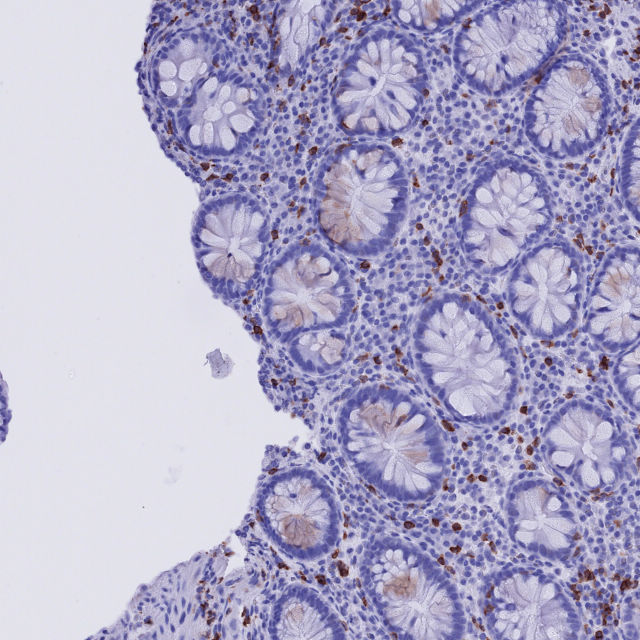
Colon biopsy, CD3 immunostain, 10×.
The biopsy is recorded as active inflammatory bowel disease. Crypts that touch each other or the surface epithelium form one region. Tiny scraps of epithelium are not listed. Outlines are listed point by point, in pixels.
Epithelium:
346,0 279,0 267,81 243,74 235,53 206,31 184,31 150,63 152,87 176,114 187,146 208,157 243,154 265,125 268,97 301,74
404,34 381,29 366,36 341,65 331,106 336,125 346,134 392,137 416,125 431,78 422,51
389,0 397,21 425,34 442,31 489,0
466,23 455,39 453,61 470,87 501,96 536,80 524,127 539,151 558,160 576,158 603,139 612,108 607,78 584,55 553,59 569,32 569,11 561,2 501,0
639,117 622,147 619,175 623,202 639,223
247,194 231,194 202,206 192,228 203,280 221,298 236,303 255,288 270,241 270,216
302,239 270,266 263,315 302,370 327,374 349,357 341,329 355,310 346,268 318,243
343,144 316,172 311,200 314,221 338,249 352,256 375,256 391,244 408,214 409,180 402,159 390,147
496,160 475,179 460,208 460,243 483,274 511,270 506,292 512,315 533,337 554,341 580,317 581,256 567,242 545,240 556,212 544,176 516,159
626,246 610,254 595,277 585,329 616,354 613,380 639,414 639,248
0,374 0,447 8,435 9,424 12,418 8,393
447,293 420,313 413,335 416,363 455,417 467,424 491,425 514,409 520,361 480,304
300,467 276,475 264,485 256,497 256,516 268,538 282,551 300,560 314,560 331,551 338,541 340,507 327,483 312,470
362,389 337,417 341,447 367,482 402,502 432,498 447,471 439,425 425,407 386,385
513,486 505,503 511,548 548,560 567,558 580,539 580,525 564,493 544,479 529,479
577,399 555,412 546,424 543,450 547,466 566,474 589,493 610,490 633,471 633,443 618,419
274,605 270,639 348,639 344,623 332,608 304,586 292,586
369,543 359,572 389,633 395,639 461,639 466,628 464,604 455,584 438,565 395,537
484,582 483,611 494,639 579,639 580,613 550,575 512,567
639,589 627,598 623,611 626,639 639,639
Epithelium makes up about 50% of the tissue, in 20 regions, 10 cut by the border.